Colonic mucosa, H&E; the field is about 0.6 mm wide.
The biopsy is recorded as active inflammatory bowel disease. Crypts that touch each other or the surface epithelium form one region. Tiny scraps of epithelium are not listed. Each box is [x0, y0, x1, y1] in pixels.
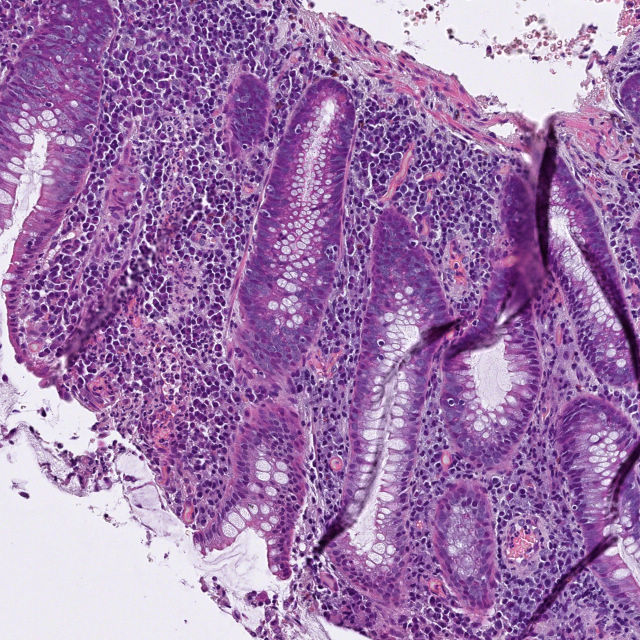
Epithelium:
[0, 0, 116, 403]
[227, 75, 271, 152]
[235, 78, 357, 380]
[620, 73, 639, 127]
[106, 166, 140, 220]
[319, 209, 453, 607]
[500, 153, 639, 388]
[440, 263, 543, 471]
[192, 403, 309, 581]
[434, 483, 496, 613]
[555, 396, 639, 635]
Epithelium makes up about 35% of the tissue, in 11 regions, 4 cut by the border.